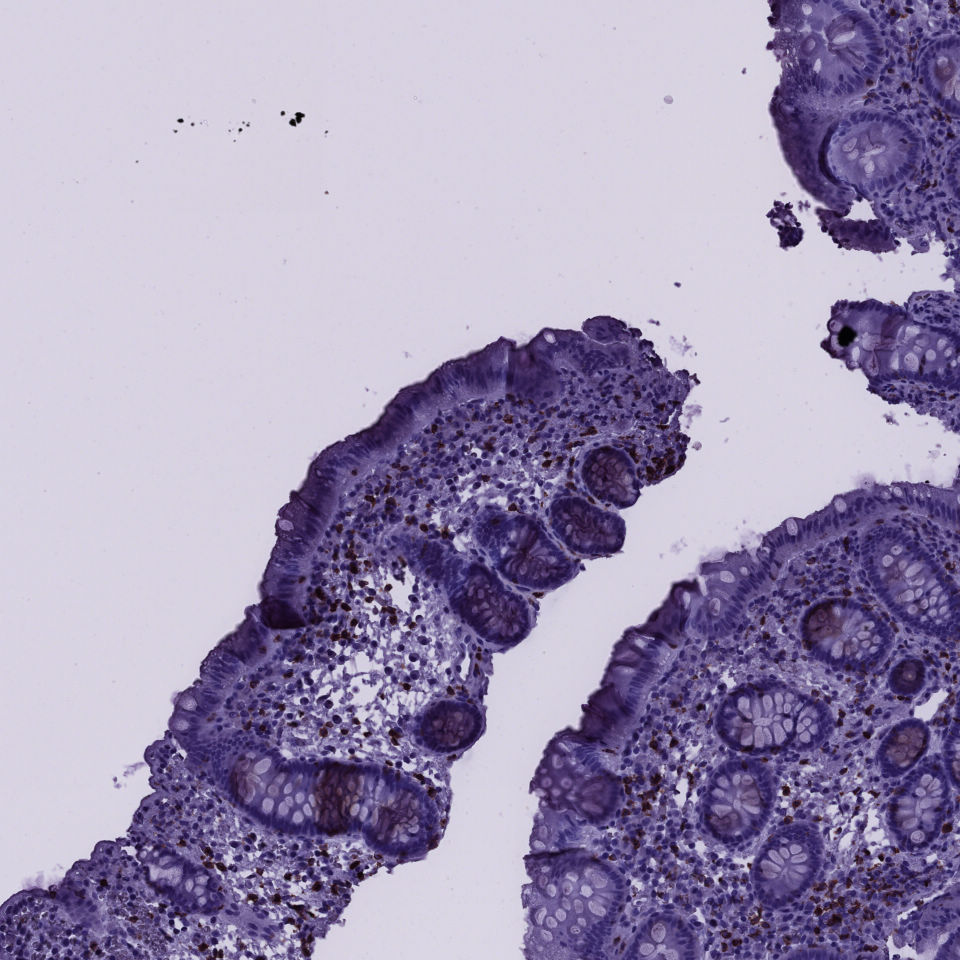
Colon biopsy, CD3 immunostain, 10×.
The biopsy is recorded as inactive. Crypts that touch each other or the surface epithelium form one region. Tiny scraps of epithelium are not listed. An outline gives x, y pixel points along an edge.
Epithelium:
(768, 0) (767, 21) (776, 31) (766, 49) (782, 69) (768, 113) (783, 160) (826, 206) (816, 210) (821, 230) (840, 248) (893, 250) (900, 243) (885, 222) (847, 218) (855, 194) (896, 188) (922, 156) (909, 124) (849, 105) (874, 83) (883, 63) (878, 32) (844, 0)
(943, 38) (921, 57) (919, 81) (937, 104) (959, 117) (959, 37)
(959, 145) (949, 154) (945, 169) (948, 187) (959, 203)
(626, 324) (596, 316) (580, 332) (549, 328) (520, 343) (500, 337) (483, 352) (449, 360) (425, 381) (402, 388) (375, 424) (324, 449) (278, 511) (276, 541) (258, 593) (240, 608) (241, 628) (207, 654) (198, 679) (174, 700) (168, 729) (145, 748) (151, 771) (162, 772) (177, 755) (233, 806) (280, 834) (359, 834) (376, 852) (402, 860) (427, 853) (439, 838) (439, 812) (429, 793) (384, 765) (286, 760) (241, 730) (211, 727) (210, 719) (241, 674) (273, 654) (297, 627) (308, 560) (338, 497) (374, 462) (437, 418) (490, 391) (554, 400) (560, 392) (557, 360) (583, 374) (628, 365) (630, 351) (621, 344)
(830, 308) (829, 335) (820, 346) (849, 369) (858, 369) (869, 380) (868, 391) (878, 393) (900, 380) (959, 391) (958, 332) (874, 300) (842, 300)
(475, 518) (474, 539) (509, 581) (531, 589) (555, 589) (570, 578) (570, 560) (530, 518) (508, 515) (493, 505)
(959, 467) (949, 486) (928, 480) (892, 481) (843, 493) (810, 515) (791, 517) (759, 546) (704, 562) (698, 576) (678, 583) (645, 625) (623, 635) (580, 727) (559, 733) (537, 769) (537, 783) (554, 793) (539, 807) (526, 858) (530, 885) (525, 952) (530, 959) (702, 959) (690, 922) (673, 913) (643, 920) (628, 947) (615, 954) (612, 941) (625, 910) (627, 883) (583, 846) (588, 830) (608, 821) (620, 803) (622, 789) (612, 768) (669, 652) (688, 636) (718, 638) (734, 632) (749, 601) (774, 583) (791, 556) (867, 522) (871, 525) (863, 533) (860, 553) (876, 594) (914, 631) (958, 641) (959, 588) (888, 516) (912, 511) (959, 529)
(551, 505) (550, 524) (571, 550) (592, 557) (609, 557) (621, 550) (626, 525) (616, 514) (578, 497) (561, 498)
(591, 449) (584, 455) (581, 469) (589, 491) (599, 500) (620, 508) (633, 505) (641, 495) (641, 472) (621, 449) (609, 445)
(385, 538) (387, 548) (402, 556) (412, 570) (447, 590) (452, 608) (478, 635) (498, 646) (513, 645) (526, 637) (531, 629) (529, 610) (495, 575) (427, 540) (408, 524) (401, 524)
(809, 608) (801, 620) (800, 635) (816, 661) (848, 675) (868, 675) (889, 655) (893, 643) (889, 627) (868, 606) (837, 597)
(476, 708) (457, 701) (436, 702) (417, 717) (412, 735) (433, 753) (447, 752) (455, 744) (478, 734) (481, 715)
(760, 761) (727, 761) (710, 776) (700, 802) (700, 818) (707, 833) (718, 843) (744, 844) (768, 823) (777, 794) (777, 780) (771, 769)
(716, 710) (715, 730) (720, 739) (733, 750) (752, 756) (811, 752) (834, 730) (834, 715) (824, 702) (776, 679) (739, 686)
(959, 691) (953, 724) (942, 745) (944, 768) (933, 762) (917, 765) (931, 745) (931, 731) (919, 719) (896, 724) (876, 754) (884, 774) (906, 777) (895, 789) (886, 820) (896, 843) (908, 852) (923, 853) (953, 816) (950, 785) (959, 789)
(919, 656) (907, 655) (896, 662) (888, 678) (891, 691) (898, 695) (914, 695) (920, 692) (925, 683) (925, 668)
(18, 893) (23, 898) (38, 898) (52, 902) (68, 921) (80, 922) (91, 931) (100, 929) (104, 924) (104, 916) (99, 904) (79, 879) (70, 878) (51, 884) (46, 888) (33, 886)
(129, 839) (136, 868) (156, 895) (186, 913) (214, 915) (220, 911) (225, 893) (207, 867) (146, 832) (136, 832)
(808, 823) (782, 827) (757, 854) (751, 877) (754, 894) (762, 905) (771, 909) (785, 907) (817, 880) (824, 842) (818, 830)
(959, 883) (897, 920) (895, 946) (919, 954) (935, 950) (933, 959) (959, 959) (959, 928) (950, 931) (959, 922)
(784, 959) (883, 959) (876, 952) (831, 951) (826, 948) (802, 948)
Epithelium makes up about 45% of the tissue, in 21 regions, 8 cut by the border.